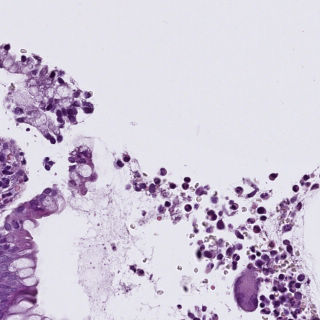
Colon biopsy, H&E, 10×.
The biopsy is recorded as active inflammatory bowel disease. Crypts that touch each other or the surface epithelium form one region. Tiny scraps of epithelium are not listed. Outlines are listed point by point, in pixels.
Epithelium:
(0, 44) (0, 69) (23, 78) (10, 83) (4, 97) (16, 125) (33, 127) (51, 145) (61, 143) (62, 132) (80, 122) (80, 110) (86, 115) (94, 112) (90, 99) (93, 92) (80, 88) (73, 78) (65, 80) (65, 70) (57, 66) (50, 69) (39, 54) (27, 55) (24, 49) (17, 56) (10, 52) (9, 42)
(57, 187) (22, 203) (0, 228) (0, 319) (49, 319) (38, 311) (38, 252) (27, 225) (63, 210)
(85, 144) (82, 144) (73, 151) (69, 158) (70, 184) (79, 193) (84, 192) (87, 189) (88, 183) (97, 178) (97, 172) (90, 148)
(253, 263) (246, 266) (233, 284) (233, 296) (236, 304) (249, 313) (258, 307) (261, 285) (265, 281) (264, 278) (259, 276) (260, 269)
Epithelium makes up about 30% of the tissue, in 4 regions, 2 cut by the border.